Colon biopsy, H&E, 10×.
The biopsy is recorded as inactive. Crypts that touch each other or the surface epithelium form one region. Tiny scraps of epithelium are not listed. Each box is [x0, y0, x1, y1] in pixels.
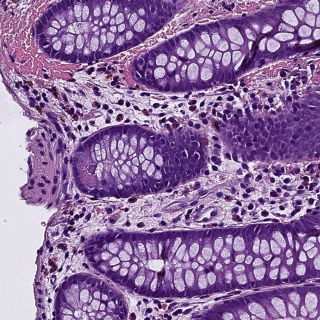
Epithelium:
[34, 0, 189, 65]
[70, 124, 209, 199]
[129, 0, 319, 95]
[220, 85, 319, 164]
[84, 208, 319, 319]
[53, 274, 129, 319]
Epithelium makes up about 55% of the tissue, in 6 regions, 5 cut by the border.